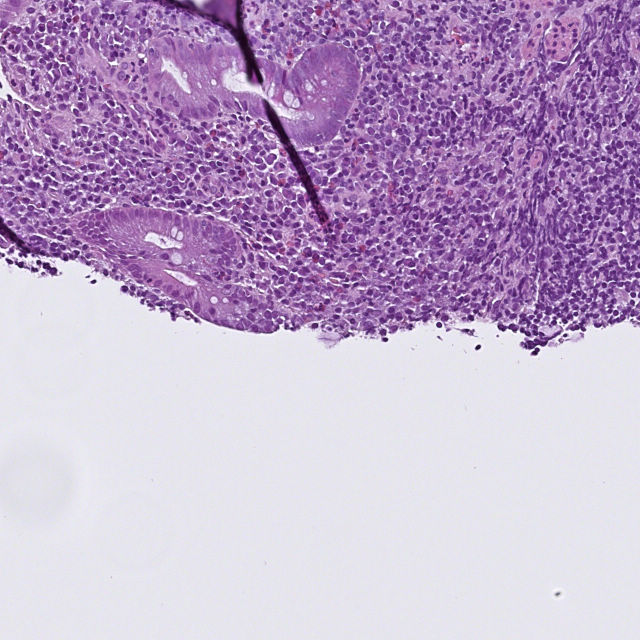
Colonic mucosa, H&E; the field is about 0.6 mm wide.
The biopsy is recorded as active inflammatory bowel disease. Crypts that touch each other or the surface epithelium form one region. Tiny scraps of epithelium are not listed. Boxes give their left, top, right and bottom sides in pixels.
Epithelium makes up about 15% of the tissue, in 3 regions, 1 cut by the border.
Epithelium:
left=0, top=0, right=29, bottom=34
left=147, top=36, right=360, bottom=147
left=76, top=206, right=273, bottom=333